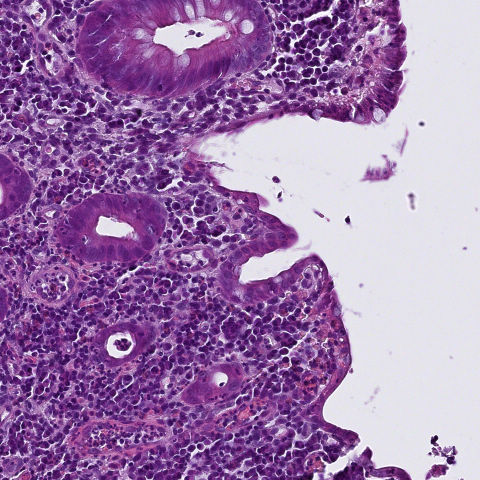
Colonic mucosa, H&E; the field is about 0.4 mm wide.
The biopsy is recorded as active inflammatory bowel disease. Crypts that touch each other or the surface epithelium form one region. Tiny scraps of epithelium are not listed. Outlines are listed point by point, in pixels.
Epithelium:
77,44 92,79 176,97 259,64 271,29 255,0 111,0 93,8; excluding 224,30 209,43 199,48 188,48 181,53 154,40 158,29 177,24 195,24 203,20 213,21
400,0 379,0 381,3 379,14 386,27 387,40 381,49 376,72 366,87 362,99 351,99 343,103 331,102 328,104 311,101 307,103 284,102 271,106 266,112 244,114 240,118 230,117 227,120 215,123 209,128 204,128 199,133 193,134 183,160 183,172 195,187 205,192 216,191 224,197 232,199 250,217 264,227 260,237 237,249 220,268 218,282 228,300 239,305 248,305 281,295 295,284 307,267 315,266 317,268 317,273 320,276 320,295 332,328 336,346 336,365 328,385 310,405 310,414 317,427 351,445 358,439 357,434 326,420 323,414 326,401 344,380 353,362 352,346 343,321 343,308 327,266 316,254 313,254 276,276 246,282 240,279 242,268 251,258 258,259 273,252 286,250 296,242 298,235 293,227 284,223 278,217 260,209 260,200 256,193 232,190 222,186 213,175 213,169 219,165 218,162 209,161 199,151 199,146 220,134 237,131 257,121 278,119 284,115 303,114 315,121 325,118 362,126 382,123 397,105 403,90 404,74 402,65 407,55 405,46 407,33 402,23
0,154 0,220 13,215 29,200 33,185 23,170
55,229 61,245 83,261 126,263 143,258 155,247 166,216 147,195 97,194; excluding 96,228 100,218 104,217 114,222 127,224 132,228 132,230 124,236 114,236 100,234 97,232
154,333 135,322 122,322 99,334 95,340 95,351 109,365 121,366 134,360 154,340
239,365 222,363 202,371 184,394 186,401 193,406 230,401 240,388 243,379
352,476 352,479 411,479 407,472 399,467 387,466 376,468 372,460 373,453 369,448 358,459 358,463 364,468 364,472 358,472
Epithelium makes up about 25% of the tissue, in 7 regions, 4 cut by the border.